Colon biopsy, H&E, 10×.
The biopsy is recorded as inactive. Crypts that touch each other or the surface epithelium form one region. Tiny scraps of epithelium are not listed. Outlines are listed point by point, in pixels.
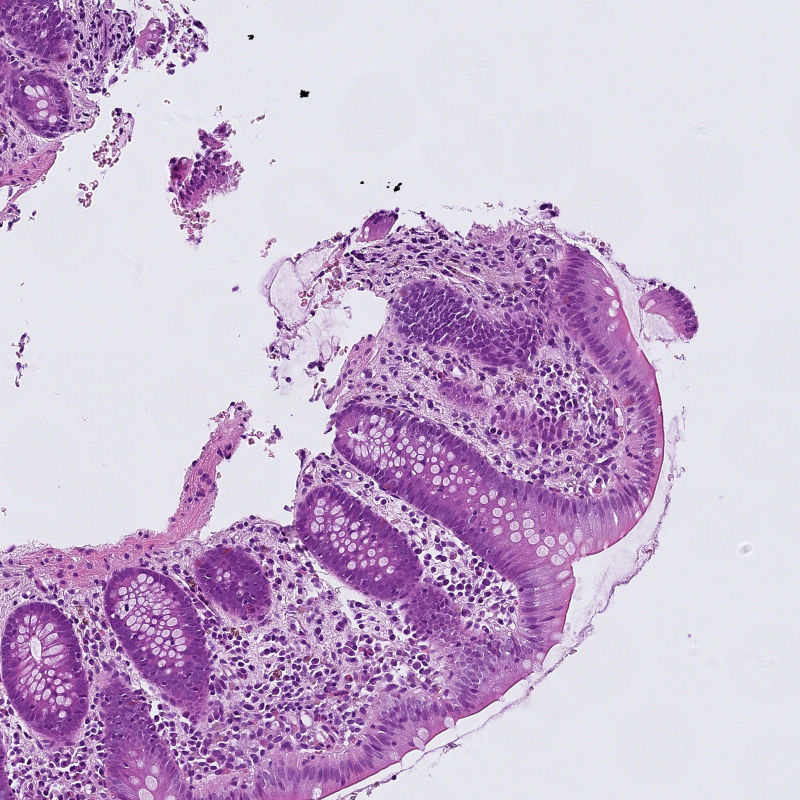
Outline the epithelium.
0,47 0,96 37,135 52,139 65,133 72,100 64,85 45,73 12,69
0,0 0,21 27,51 58,63 68,57 74,32 52,0
156,16 153,16 148,21 137,42 137,48 140,53 150,59 161,51 167,31 164,24
227,121 221,122 211,132 199,128 197,136 201,150 193,157 175,157 170,161 167,191 175,195 170,204 173,211 181,214 197,209 232,177 233,172 228,165 232,155 224,147 230,135 235,135 236,131
588,249 566,247 554,286 565,327 624,408 628,431 622,467 605,493 566,496 508,477 443,425 383,405 353,402 333,415 330,426 334,446 385,492 437,519 517,588 516,631 466,633 458,608 422,582 421,565 404,534 348,492 321,485 298,507 299,537 342,583 403,603 414,630 447,652 447,689 438,697 384,698 358,744 345,754 276,755 251,785 233,788 228,782 191,783 146,708 128,688 115,684 105,689 101,703 112,799 324,799 425,747 544,663 564,630 577,582 573,563 611,547 635,527 653,500 665,456 656,373 639,350 618,288
397,215 392,211 375,213 359,230 356,240 365,242 382,239 391,231 397,220
392,307 393,330 412,345 448,348 507,369 525,365 536,353 535,332 525,317 486,314 445,282 409,283
439,382 438,390 441,395 462,409 485,410 490,404 488,396 480,387 449,378 443,378
644,296 640,303 643,309 663,317 677,335 693,338 699,328 698,317 692,303 682,292 661,285
496,408 503,427 513,437 532,447 550,444 564,435 564,428 540,408 503,405
31,602 19,607 5,625 3,683 27,725 63,742 78,732 90,702 83,656 67,616 52,604
117,571 104,592 104,611 142,677 189,719 202,718 212,665 191,601 170,577 132,566
195,561 196,578 202,589 223,609 246,621 258,621 267,614 272,593 261,567 239,548 219,546
0,731 0,799 17,799 10,787 7,773 7,753
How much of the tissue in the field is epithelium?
About 40%.